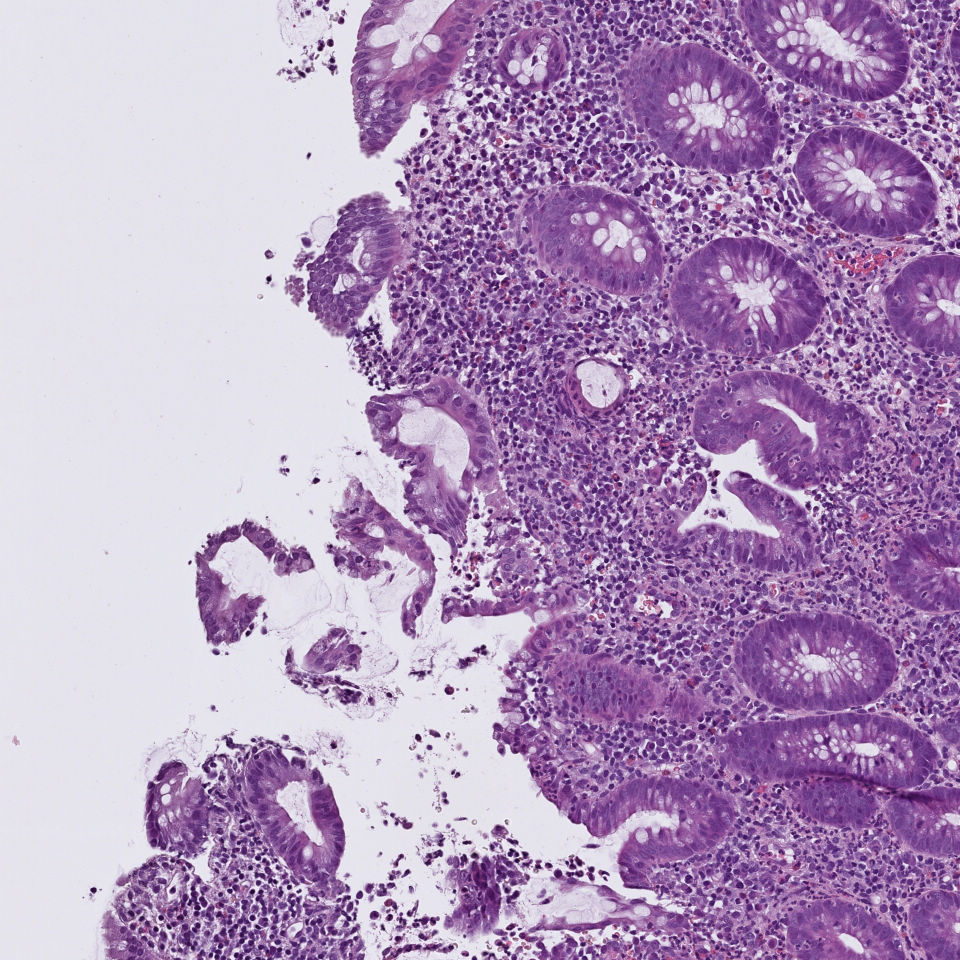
Colon biopsy, H&E, 10×.
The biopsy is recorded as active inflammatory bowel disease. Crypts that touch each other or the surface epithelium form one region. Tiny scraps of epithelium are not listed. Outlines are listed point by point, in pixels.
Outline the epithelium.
495,0 455,0 401,65 394,60 399,43 376,45 374,34 393,26 414,0 373,0 357,33 350,77 360,145 368,155 385,149 416,103 449,88 482,14
556,35 532,29 509,39 496,65 501,79 521,93 548,89 563,76 567,65 564,48
621,74 636,121 677,163 732,175 771,161 780,120 752,76 696,44 656,47; excluding 692,108 700,105 714,105 721,110 723,116 722,125 717,127 698,122
740,0 754,46 794,82 864,103 904,83 908,44 874,0; excluding 807,20 817,19 824,21 828,27 833,29 841,37 846,45 855,47 854,50 856,52 856,57 853,60 843,60 837,55 832,55 824,51 819,44 818,36 813,34 806,27
807,140 795,163 814,210 844,230 892,240 917,232 934,214 939,195 932,176 900,145 853,126 820,130; excluding 845,172 850,169 857,169 861,171 873,182 875,188 869,192 855,188 845,176
380,195 353,199 344,208 323,253 309,267 308,307 332,332 346,330 364,314 403,259 398,219
539,197 529,225 545,264 622,297 656,284 664,270 663,247 634,202 595,186 561,188; excluding 619,222 626,228 629,239 623,246 615,245 610,251 606,252 604,250 604,246 612,235 612,223
678,271 671,303 681,325 735,355 759,359 799,345 826,305 818,280 759,238 717,239; excluding 773,301 767,305 752,304 748,299 741,298 735,291 734,286 736,284 743,284 750,289 754,289 758,285 768,283 768,291
922,257 907,266 884,292 890,324 901,338 921,350 959,357 959,313 939,305 943,300 952,308 959,307 959,257
374,399 366,409 374,438 387,455 410,468 404,484 403,513 419,529 426,526 428,533 455,548 465,533 476,494 483,497 483,508 489,515 483,525 496,546 492,556 497,562 489,577 496,600 447,597 442,603 442,622 519,612 533,619 545,617 505,671 512,684 501,700 505,722 495,726 499,739 520,753 546,800 596,837 608,836 644,813 664,814 672,821 669,826 636,827 618,856 624,885 648,891 653,870 661,861 710,850 723,839 735,816 732,804 704,783 665,775 633,778 602,799 587,799 571,789 569,773 556,748 531,723 524,700 529,674 561,640 571,622 568,611 587,593 565,580 548,587 538,577 541,567 530,555 524,520 501,484 499,454 489,423 457,382 440,378 421,389; excluding 413,404 417,404 421,410 434,410 447,415 465,434 468,442 467,464 457,483 443,466 436,464 435,454 426,444 410,444 402,439 401,421 406,415 415,412
583,357 566,378 567,393 581,413 601,419 625,401 631,384 620,365 606,359; excluding 583,366 598,365 609,368 613,372 615,379 620,384 620,389 612,401 602,406 596,406 586,397 583,382 579,375
697,405 693,435 702,448 724,455 753,440 767,473 796,490 851,471 874,432 864,410 778,372 723,379
351,476 343,491 342,509 337,513 334,525 337,530 336,537 346,539 349,545 333,546 330,549 333,564 339,574 345,573 352,579 366,581 392,569 390,562 381,560 378,556 385,547 406,556 418,568 421,577 419,585 404,599 401,606 402,631 413,639 417,636 417,619 422,615 435,586 437,567 434,555 421,534 405,527 377,501 372,491 357,476
657,521 657,538 666,547 693,549 752,570 795,573 812,565 817,557 811,525 802,507 792,497 744,471 735,471 724,483 727,490 758,520 773,527 777,536 753,530 730,530 716,523 700,524 680,533 682,521 692,512 706,487 705,477 700,473 690,476 682,486 679,500
305,546 287,548 270,530 248,520 208,537 207,548 195,555 194,562 200,617 212,642 230,644 237,641 256,617 262,602 261,598 247,594 236,598 231,596 221,576 210,566 220,548 226,543 244,537 274,564 277,573 287,576 292,573 302,574 315,568 315,562
305,656 306,665 312,670 323,673 338,669 357,671 361,663 362,649 360,646 352,642 351,637 345,628 334,627 324,637 321,638
736,649 734,665 750,690 791,711 869,704 889,689 897,670 892,649 873,628 824,612 759,624
902,531 883,554 890,588 922,611 959,610 959,523 919,524
174,760 165,763 148,786 147,838 155,848 193,854 200,850 207,834 207,787 200,778 189,775 185,763
265,751 250,762 246,772 249,802 290,869 326,887 346,846 333,791 305,759 288,757 280,749; excluding 290,784 305,784 307,787 311,815 321,837 319,843 298,826 277,799 278,792 283,791
548,679 556,696 565,699 581,713 602,721 627,719 660,710 687,722 701,710 700,701 661,677 605,662 598,657 564,656
723,742 718,761 725,768 768,782 813,778 797,795 807,821 865,827 876,811 878,790 899,790 887,806 896,834 918,852 959,855 959,788 903,792 926,780 938,754 922,733 899,719 843,713 752,723
953,713 938,726 938,733 941,738 945,741 959,748 959,711
486,860 462,872 459,905 445,919 448,929 470,936 487,934 496,927 501,913 507,909 502,903 492,865
531,930 533,932 570,931 581,933 602,930 611,926 630,930 634,935 664,935 683,929 687,925 687,920 683,915 668,910 661,903 649,903 645,897 627,899 606,884 597,884 595,891 598,896 612,906 600,920 571,923 565,917 560,917 549,924 543,919
554,873 554,880 560,884 559,890 563,893 571,892 574,889 581,889 588,885 587,882 583,880 567,877 559,870
931,892 912,906 909,912 911,930 923,949 936,959 959,959 959,895
105,921 107,959 157,959 151,950 116,919 110,917
787,922 788,940 798,959 906,959 893,929 874,910 855,901 815,901 797,909
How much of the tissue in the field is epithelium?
About 40%.